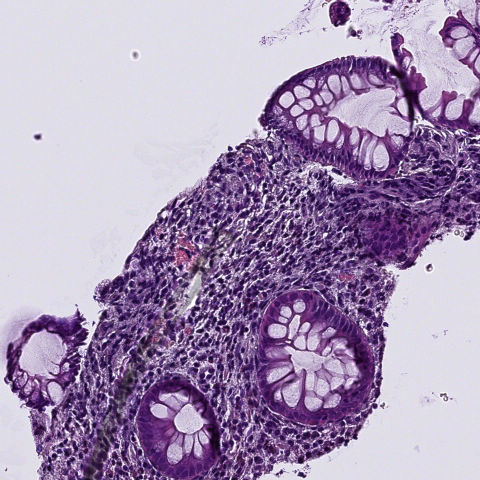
Colon biopsy, H&E, 10×.
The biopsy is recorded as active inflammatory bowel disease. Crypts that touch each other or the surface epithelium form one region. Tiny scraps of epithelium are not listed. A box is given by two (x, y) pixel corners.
Epithelium:
(262, 2)-(479, 181)
(329, 0)-(351, 27)
(365, 219)-(411, 260)
(4, 311)-(89, 411)
(137, 377)-(222, 479)
(256, 290)-(375, 426)
Epithelium makes up about 30% of the tissue, in 6 regions, 3 cut by the border.